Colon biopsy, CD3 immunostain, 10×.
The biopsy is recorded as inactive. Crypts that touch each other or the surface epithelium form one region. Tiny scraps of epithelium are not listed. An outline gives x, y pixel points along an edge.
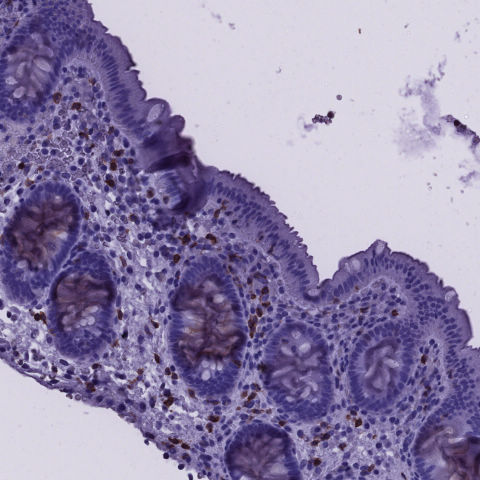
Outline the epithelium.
31,0 32,14 0,52 1,115 17,125 33,123 46,112 66,66 83,62 101,79 111,114 136,142 163,201 183,215 216,203 241,236 280,266 296,299 312,307 337,304 374,279 392,281 405,298 405,312 370,328 354,345 346,372 352,399 366,414 387,411 405,392 419,351 434,336 442,346 447,396 420,428 412,447 414,468 421,479 479,479 479,347 472,344 471,320 457,293 425,263 382,241 346,257 322,279 303,238 269,195 239,174 198,159 182,135 183,117 173,115 166,100 148,95 127,47 95,19 86,0
46,182 7,221 0,283 10,300 24,304 39,299 54,278 48,318 57,349 73,360 95,359 113,339 117,287 110,267 95,254 58,273 79,236 81,205 65,184
204,255 173,293 166,340 187,385 206,398 226,397 240,375 246,323 228,266
292,322 270,338 261,378 267,395 279,409 301,423 314,423 328,413 334,400 328,345 315,328
228,445 224,462 231,479 303,479 293,443 284,432 266,423 246,425
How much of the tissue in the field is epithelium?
About 50%.